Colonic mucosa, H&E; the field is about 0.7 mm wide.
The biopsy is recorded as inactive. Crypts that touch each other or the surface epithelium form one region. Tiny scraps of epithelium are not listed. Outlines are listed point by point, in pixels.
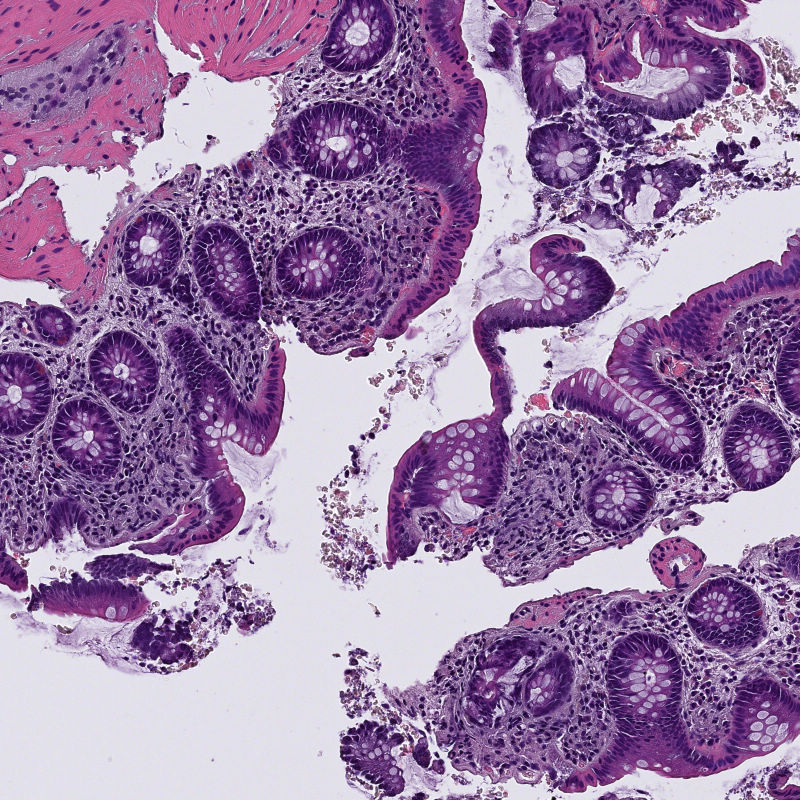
Epithelium:
466,0 424,1 425,31 452,91 447,116 404,132 363,107 322,101 292,119 268,145 273,160 291,154 307,174 339,183 368,175 397,156 416,182 441,198 443,226 433,244 429,267 391,313 381,331 387,340 403,335 456,284 480,219 478,167 486,139 488,100 463,37
384,0 343,1 321,47 326,65 341,74 353,75 370,70 387,55 397,27
493,0 501,13 487,40 489,64 508,70 515,33 522,32 527,103 545,118 578,106 592,91 602,126 629,143 652,133 653,120 683,120 717,102 733,78 754,93 766,82 749,45 706,33 735,27 762,0 631,0 622,35 603,55 595,53 594,18 586,9 564,7 553,22 530,31 530,0; excluding 612,87 613,84 634,80 639,76 645,65 665,71 679,70 684,75 683,81 674,88 660,92 653,97 633,91 623,92
537,129 528,143 527,160 542,183 553,188 572,187 595,172 601,151 581,128 553,123
149,211 127,229 121,262 134,284 164,289 172,283 180,263 183,239 174,220 159,211
213,223 195,237 192,266 197,281 216,311 243,324 253,322 260,311 261,296 249,246 233,228
345,231 335,227 310,229 282,250 276,278 287,294 315,301 349,291 366,279 370,270 366,253
580,241 564,234 540,239 530,250 530,268 542,284 541,295 504,300 476,318 474,340 490,375 493,409 426,433 404,454 388,496 390,560 403,561 417,552 422,540 419,512 444,512 453,498 484,510 500,498 512,458 504,421 513,413 514,397 499,336 577,324 610,301 613,281 597,261 577,254
799,230 779,260 760,262 711,285 659,319 649,317 626,327 614,343 606,373 593,368 576,371 554,388 553,403 609,420 663,469 682,474 696,468 706,449 704,429 690,403 657,372 656,355 672,349 708,359 724,322 740,305 799,291
570,217 572,223 581,222 598,231 621,229 624,226 622,212 598,200 586,200 580,203
621,203 635,203 643,187 652,187 660,198 655,205 655,214 662,216 678,202 684,190 694,186 702,170 685,158 664,163 645,163 634,158 631,160 631,167 621,179
20,351 0,355 0,434 12,438 29,433 47,417 54,395 49,373 38,360
42,306 34,316 34,328 39,337 45,343 55,347 68,344 75,331 73,320 59,307
108,333 89,358 91,378 118,407 132,414 142,414 155,401 160,383 159,366 149,349 126,331
279,341 274,340 267,351 257,399 247,403 239,398 231,380 190,328 176,325 165,333 166,349 186,391 191,435 189,470 206,491 209,510 196,501 180,503 159,524 137,534 135,540 157,535 183,509 186,515 161,538 132,545 130,549 175,556 188,548 213,543 237,526 246,500 226,459 226,445 234,444 255,456 265,455 273,445 286,398 287,356
799,324 786,339 775,373 778,394 786,408 799,417
0,458 0,583 16,593 30,589 31,607 51,614 102,619 112,623 138,618 148,605 147,598 139,588 117,579 157,574 162,570 170,570 171,566 133,553 102,555 85,564 84,569 89,569 93,577 91,580 75,577 68,581 55,580 48,584 30,586 27,573 8,552 1,532 3,467
89,516 79,504 68,500 59,501 47,517 47,530 41,544 50,540 60,541 83,531 88,526
68,402 55,420 53,448 67,465 87,479 107,481 120,467 123,454 120,429 100,404 87,399
629,463 608,466 587,492 586,511 591,521 614,533 633,530 644,520 656,499 656,490 648,475
744,403 732,413 721,447 733,480 745,491 755,492 774,485 787,473 794,446 773,412 758,403
134,633 133,646 165,664 175,663 189,654 188,633 178,626 172,628 168,622 162,625 143,623
569,657 552,654 534,668 538,651 531,639 515,636 501,642 478,662 465,694 464,715 477,725 489,721 504,706 523,704 538,717 558,711 575,678
558,783 579,794 637,770 686,780 730,770 799,736 799,697 766,676 744,679 730,729 717,746 702,747 683,721 684,675 676,648 657,634 637,632 615,646 606,664 611,740 594,763
709,581 685,606 686,619 695,635 724,652 739,653 756,647 767,630 761,599 736,579
785,549 774,558 778,570 784,576 799,583 799,549
365,721 352,728 342,740 341,756 357,774 377,785 386,795 395,796 404,790 406,783 395,754 396,750 404,748 404,737 378,722
778,769 770,777 768,783 769,791 773,798 799,799 799,785 789,782 792,773 786,768 782,767
Epithelium makes up about 40% of the tissue, in 28 regions, 10 cut by the border.